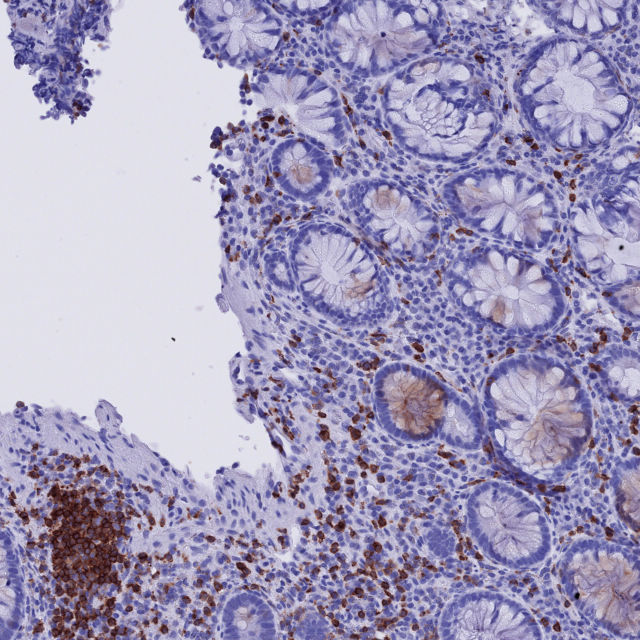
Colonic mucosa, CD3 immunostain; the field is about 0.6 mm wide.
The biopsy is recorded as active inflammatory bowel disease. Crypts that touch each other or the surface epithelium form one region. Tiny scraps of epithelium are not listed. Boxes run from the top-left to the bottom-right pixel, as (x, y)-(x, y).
Epithelium:
(192, 0)-(285, 69)
(247, 65)-(347, 200)
(265, 0)-(499, 163)
(514, 36)-(634, 152)
(534, 0)-(629, 38)
(263, 223)-(396, 331)
(348, 179)-(439, 261)
(443, 167)-(560, 249)
(447, 245)-(565, 336)
(571, 146)-(639, 321)
(374, 356)-(594, 489)
(597, 344)-(639, 404)
(467, 481)-(551, 569)
(611, 457)-(639, 534)
(0, 529)-(25, 639)
(223, 593)-(277, 639)
(297, 613)-(330, 639)
(440, 591)-(543, 639)
(559, 539)-(639, 639)
Epithelium makes up about 40% of the tissue, in 19 regions, 11 cut by the border.